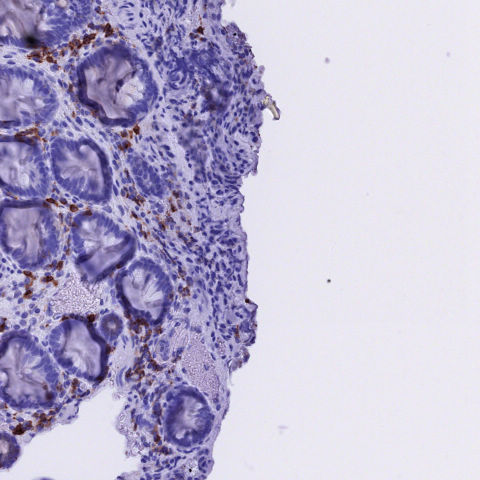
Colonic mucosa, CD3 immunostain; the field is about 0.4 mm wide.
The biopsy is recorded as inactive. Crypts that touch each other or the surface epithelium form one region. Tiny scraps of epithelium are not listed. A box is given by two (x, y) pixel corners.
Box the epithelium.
(0, 66)-(59, 129)
(0, 0)-(93, 49)
(76, 43)-(158, 126)
(0, 135)-(60, 269)
(50, 138)-(114, 203)
(70, 210)-(173, 327)
(127, 153)-(166, 199)
(0, 331)-(61, 410)
(49, 313)-(124, 384)
(0, 432)-(20, 471)
(164, 387)-(215, 450)
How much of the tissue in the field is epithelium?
About 35%.